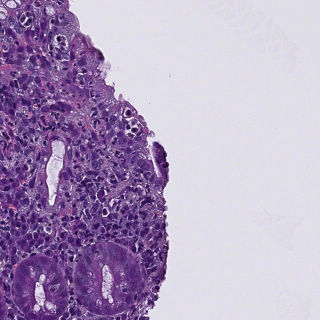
Colonic mucosa, H&E; the field is about 0.3 mm wide.
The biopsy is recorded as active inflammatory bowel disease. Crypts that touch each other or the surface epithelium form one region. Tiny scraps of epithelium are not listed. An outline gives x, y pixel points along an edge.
Epithelium:
0,0 0,37 25,38 63,54 90,105 119,135 140,174 157,192 162,192 169,181 167,151 159,141 148,141 152,132 130,102 115,96 114,86 106,82 101,70 105,57 80,31 69,1
99,243 83,252 76,266 74,284 77,297 87,310 112,316 140,299 144,282 137,263 124,248
33,256 24,261 15,273 15,302 29,319 58,319 68,305 68,287 62,271 53,260
Epithelium makes up about 35% of the tissue, in 3 regions, 2 cut by the border.